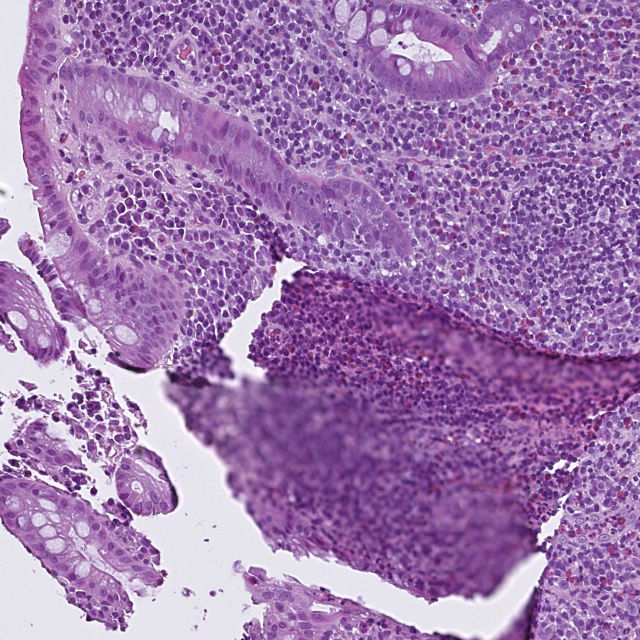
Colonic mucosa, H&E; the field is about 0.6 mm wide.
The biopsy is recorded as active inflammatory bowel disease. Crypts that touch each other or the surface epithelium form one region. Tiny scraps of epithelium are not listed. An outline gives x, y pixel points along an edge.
Epithelium:
31,0 18,75 19,126 41,239 50,250 43,254 43,247 29,237 18,247 48,287 60,318 52,315 25,271 0,261 0,321 36,360 48,363 63,356 70,344 61,323 66,321 81,331 95,327 114,364 144,374 171,348 184,307 167,277 125,268 76,224 56,177 57,160 43,116 54,79 64,85 64,106 80,127 120,146 159,151 227,176 268,209 349,245 400,256 410,252 407,229 362,182 298,174 250,127 164,83 76,61 59,68 64,57 58,35 60,0
320,0 334,35 371,74 427,102 479,94 502,60 532,45 542,29 538,13 521,0 490,7 475,28 406,1; excluding 389,44 397,35 412,33 420,41 431,43 450,54 452,58 450,60 433,61 431,55 425,53 414,60 393,53 389,49
25,420 5,448 23,464 63,487 4,473 0,476 2,521 72,584 132,612 133,604 118,575 152,588 165,580 163,571 156,568 161,563 160,551 131,525 134,514 166,514 178,504 178,494 162,461 146,448 133,451 116,473 119,499 104,502 101,513 79,494 87,484 81,457 68,449 63,439 54,436 47,423
252,567 243,577 245,589 255,605 265,603 269,609 262,621 253,618 242,626 240,639 317,639 329,621 326,613 311,609 321,590 286,574 279,580 268,577 261,567
Epithelium makes up about 25% of the tissue, in 4 regions, 4 cut by the border.